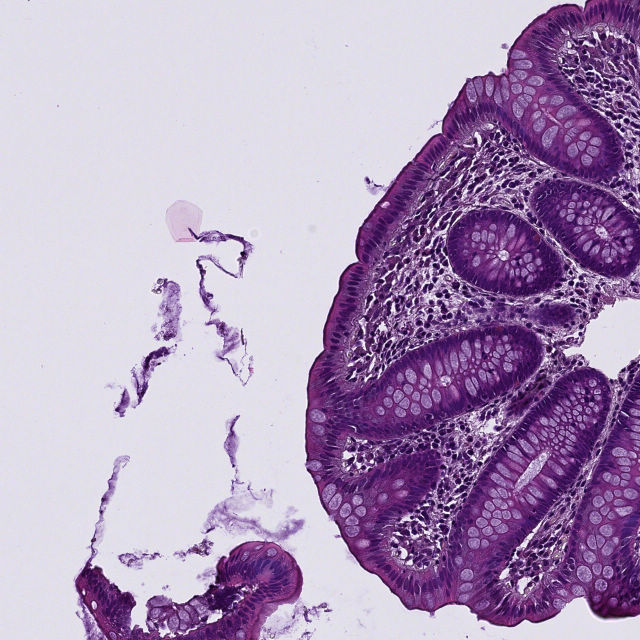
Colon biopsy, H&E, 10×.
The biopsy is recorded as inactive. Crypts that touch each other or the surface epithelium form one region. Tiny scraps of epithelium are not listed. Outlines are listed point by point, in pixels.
Epithelium:
639,0 554,7 523,32 502,73 470,79 440,131 401,171 360,228 356,259 339,280 322,351 309,372 306,468 353,556 412,610 432,613 465,606 482,620 512,628 524,621 549,620 583,598 603,617 639,616 639,372 577,508 565,556 529,593 509,586 503,571 591,457 613,400 602,372 586,367 567,374 503,441 457,515 444,552 425,569 397,559 393,532 436,486 439,453 430,449 405,455 359,476 344,470 351,438 400,438 472,412 522,384 538,368 543,346 518,325 479,327 436,340 360,385 350,376 348,350 374,268 439,166 486,126 503,126 532,155 574,177 602,182 619,172 624,161 619,137 564,79 560,53 574,38 596,28 621,33 639,47
452,228 447,253 455,272 467,282 515,298 545,293 560,282 559,255 519,216 484,208 468,213
537,188 533,210 582,267 611,279 635,271 639,223 616,197 567,180 548,180
572,314 567,306 563,304 554,304 536,312 533,319 536,323 544,326 559,327 564,325 571,318
304,579 294,558 280,546 245,542 220,559 214,582 204,593 185,603 153,598 147,605 145,630 131,628 132,596 97,567 87,566 75,586 107,639 261,639 268,618 300,596
Epithelium makes up about 60% of the tissue, in 5 regions, 3 cut by the border.